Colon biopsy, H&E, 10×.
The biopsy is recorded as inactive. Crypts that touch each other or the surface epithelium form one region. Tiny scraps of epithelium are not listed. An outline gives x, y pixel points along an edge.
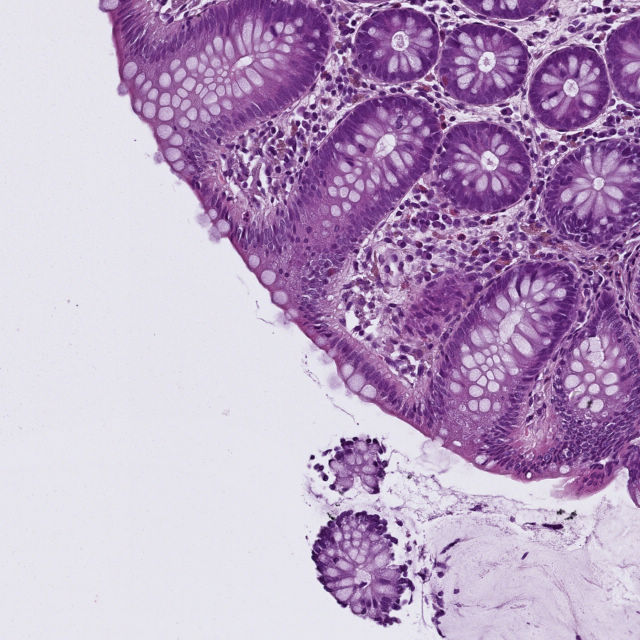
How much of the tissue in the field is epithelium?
About 60%.
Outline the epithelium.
99,1 119,94 198,199 211,237 228,240 350,393 482,471 524,483 559,479 573,500 626,473 639,508 639,348 610,294 561,355 543,436 525,439 530,395 580,305 569,266 527,262 500,277 424,384 406,386 347,331 339,298 350,257 432,169 442,134 425,101 393,95 358,106 286,198 246,209 221,179 221,152 306,95 331,46 325,16 299,0 229,0 165,22 146,0
356,36 355,65 364,75 382,83 407,83 424,77 440,57 438,74 446,90 479,107 510,98 530,64 528,49 516,36 481,23 457,27 442,47 435,23 409,8 377,13
458,124 447,134 433,183 437,190 475,213 494,213 514,205 532,177 531,161 520,140 493,122
461,1 472,10 487,17 496,19 518,20 535,14 550,0 461,0
639,17 610,36 605,62 585,45 559,50 543,62 529,91 531,108 540,122 565,132 594,122 611,93 606,61 619,94 639,106
639,145 607,139 567,155 543,197 543,211 551,227 591,248 611,241 638,221
476,277 471,273 457,274 429,284 411,304 401,328 409,333 435,322 469,294 477,284
330,515 312,546 319,580 356,616 383,627 398,624 390,613 401,609 410,583 406,568 395,562 396,540 387,521 352,509
343,437 327,463 335,478 330,489 344,495 359,484 368,494 379,495 390,463 381,457 387,451 386,445 376,437